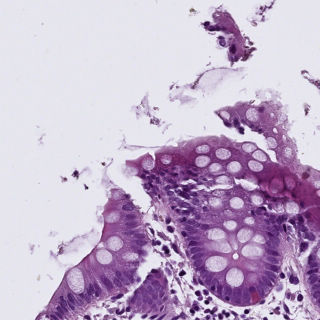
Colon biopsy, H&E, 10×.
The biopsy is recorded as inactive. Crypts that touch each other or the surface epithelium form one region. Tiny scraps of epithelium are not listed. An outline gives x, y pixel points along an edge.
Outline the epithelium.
129,164 173,213 191,264 216,297 236,307 262,301 297,243 312,246 303,276 319,311 319,170 300,161 278,106 241,102 218,113 226,127 261,135 265,149 207,136
217,8 211,18 202,23 203,29 210,34 217,35 217,44 227,51 227,59 231,65 249,60 256,51 253,42 243,34 230,12
120,188 111,191 102,214 98,244 67,271 35,319 78,319 92,306 126,292 137,281 139,268 149,251 150,238 140,209
160,270 153,270 146,277 142,285 128,300 130,308 143,314 155,314 169,304 169,284
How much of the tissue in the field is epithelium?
About 65%.